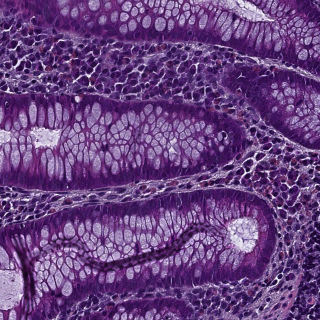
Colon biopsy, H&E, 10×.
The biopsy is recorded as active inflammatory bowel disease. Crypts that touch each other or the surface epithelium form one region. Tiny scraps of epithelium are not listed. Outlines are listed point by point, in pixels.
Epithelium:
(0, 93) (0, 187) (90, 191) (188, 178) (248, 144) (239, 123) (200, 105)
(0, 0) (8, 12) (82, 37) (226, 46) (319, 76) (319, 9) (311, 0)
(228, 72) (225, 84) (240, 92) (269, 125) (293, 142) (319, 150) (319, 82) (285, 69) (240, 66)
(275, 215) (252, 193) (217, 188) (8, 225) (0, 272) (22, 277) (22, 296) (0, 306) (0, 319) (53, 319) (87, 296) (258, 279) (276, 247)
(194, 314) (180, 300) (159, 297) (117, 303) (81, 319) (194, 319)
Epithelium makes up about 65% of the tissue, in 5 regions, 5 cut by the border.